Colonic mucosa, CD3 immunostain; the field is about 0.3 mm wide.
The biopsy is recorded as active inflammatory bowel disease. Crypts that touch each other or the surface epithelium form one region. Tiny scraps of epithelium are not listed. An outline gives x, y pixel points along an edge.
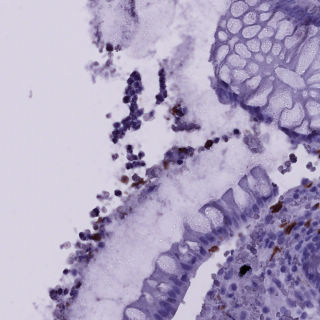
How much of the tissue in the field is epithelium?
About 35%.
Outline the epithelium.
(230, 0) (209, 52) (215, 94) (296, 143) (319, 143) (319, 0)
(265, 165) (253, 165) (183, 220) (180, 237) (153, 261) (120, 319) (174, 319) (199, 270) (276, 200) (280, 187)
(303, 249) (301, 253) (301, 269) (306, 279) (319, 293) (319, 235)